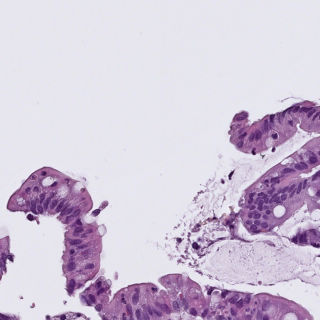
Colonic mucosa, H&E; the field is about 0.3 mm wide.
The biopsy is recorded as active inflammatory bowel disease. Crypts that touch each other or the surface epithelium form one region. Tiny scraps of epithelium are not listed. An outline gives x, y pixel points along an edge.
Epithelium:
312,101 296,103 256,121 242,112 231,123 230,140 241,152 252,155 275,150 299,133 309,138 245,190 240,218 251,235 275,235 300,211 319,213 319,105
8,199 7,209 24,213 31,222 37,222 40,217 54,217 63,226 62,271 66,292 70,296 79,293 82,301 94,307 102,319 167,319 173,315 204,319 313,319 303,307 289,299 269,293 202,286 183,274 166,275 157,283 135,284 113,293 101,272 103,238 97,222 99,212 85,187 80,187 77,180 57,169 43,166
290,239 291,242 300,246 319,248 319,225 309,225 304,229 299,229
Epithelium makes up about 60% of the tissue, in 3 regions, 3 cut by the border.